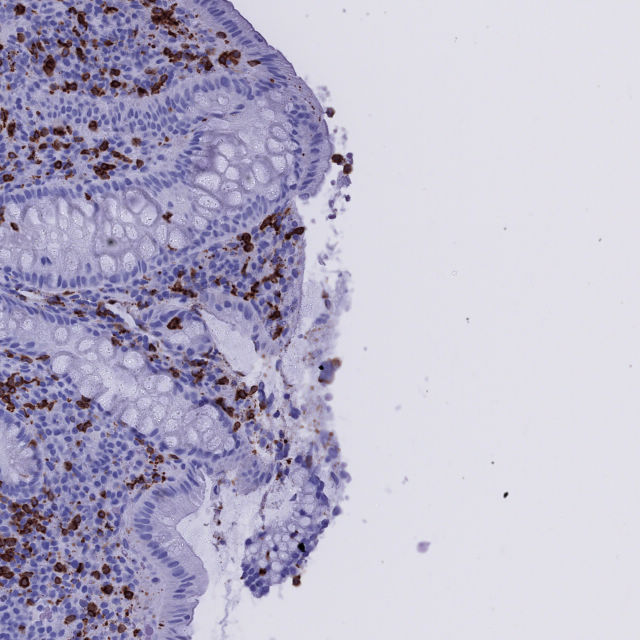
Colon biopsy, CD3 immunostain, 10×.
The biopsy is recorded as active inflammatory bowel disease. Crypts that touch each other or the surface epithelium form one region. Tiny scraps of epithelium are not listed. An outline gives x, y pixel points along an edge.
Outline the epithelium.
322,104 230,0 177,0 247,72 133,99 42,96 36,109 67,129 130,136 171,154 134,178 2,194 0,275 49,293 126,285 291,201 307,204 322,192 335,156
0,292 0,348 37,361 80,404 137,443 186,460 128,515 132,552 160,581 156,639 194,639 210,574 181,526 227,488 256,496 260,511 277,513 243,545 240,579 250,594 266,598 301,572 337,502 316,441 267,458 225,404 189,388 137,338 123,340 84,317
139,314 150,335 173,356 207,357 219,343 240,343 266,360 282,354 252,306 231,295 206,291 189,308 167,302 148,306
0,406 0,490 26,495 40,482 41,452 31,431
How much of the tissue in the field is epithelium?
About 50%.